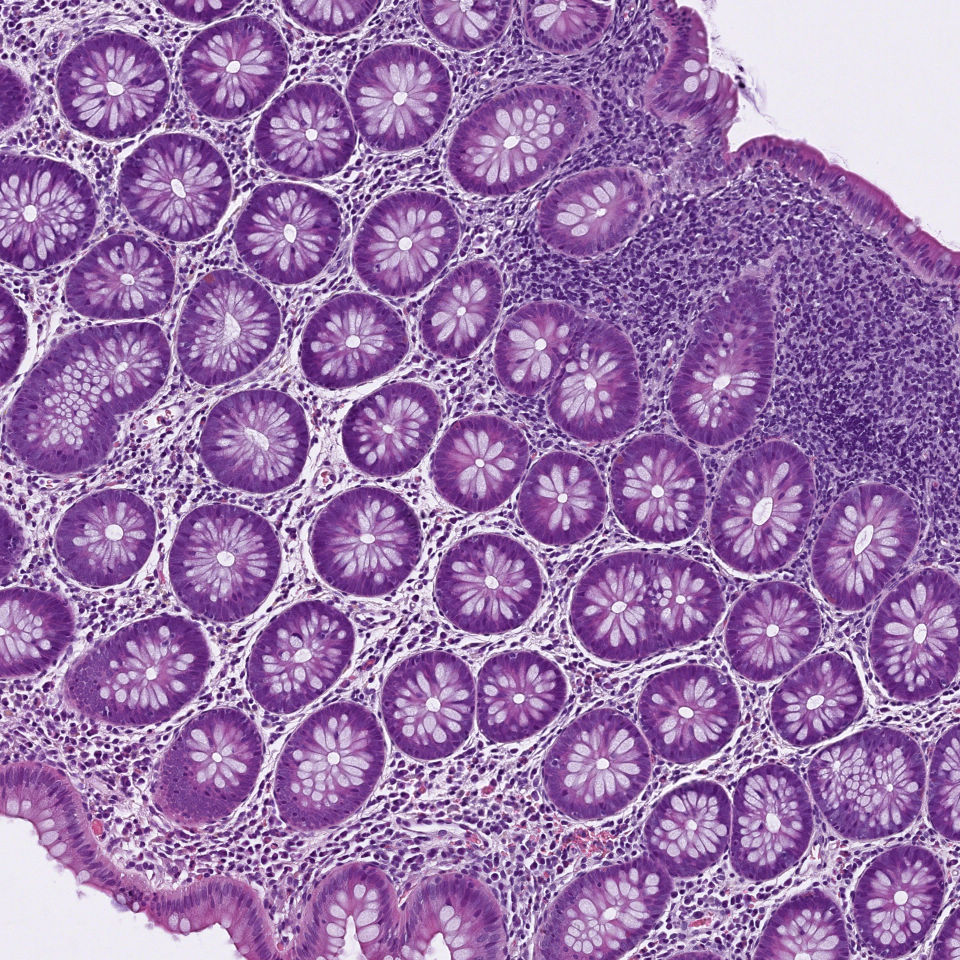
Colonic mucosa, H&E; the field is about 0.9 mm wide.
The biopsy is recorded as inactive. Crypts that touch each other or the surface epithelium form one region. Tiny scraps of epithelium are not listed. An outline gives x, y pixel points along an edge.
Epithelium:
0,64 0,132 25,116 28,108 28,93 19,76
125,33 87,40 58,69 59,101 67,118 78,130 103,141 136,135 153,123 171,92 158,51
158,0 175,17 195,23 218,18 243,0
258,16 205,30 182,55 183,87 205,114 225,121 248,114 285,79 288,50 275,27
446,68 414,45 383,48 353,74 346,90 351,112 334,89 300,83 263,114 255,132 257,150 276,171 313,180 334,174 349,161 356,127 375,149 415,149 444,123 453,92
280,0 285,11 300,25 329,36 361,25 380,1
421,17 437,39 470,52 500,38 514,0 421,0
587,97 565,86 529,85 488,101 454,135 448,153 452,176 467,192 507,196 534,184 578,142 592,115
525,26 532,40 562,55 579,52 604,34 613,0 527,0
651,0 670,33 671,49 664,68 647,76 645,94 654,112 686,121 692,130 681,167 685,181 708,188 729,180 752,163 778,163 820,187 854,218 883,234 927,278 959,283 959,251 927,233 879,188 814,148 769,134 731,151 728,132 739,108 736,83 711,65 707,30 694,10 679,7 675,0
0,153 0,259 29,272 64,261 93,232 98,206 91,186 65,163
141,238 112,236 70,273 65,292 80,314 144,321 91,327 63,338 23,383 7,413 6,438 36,470 64,476 100,464 113,447 120,418 167,384 170,346 145,319 169,304 176,274 168,256
160,134 126,160 119,194 143,227 174,242 194,241 212,232 225,214 233,186 230,171 206,140
268,184 255,192 234,232 236,248 246,264 263,277 297,285 314,278 332,258 342,233 340,212 333,199 320,190 288,182
434,193 393,194 365,218 353,262 369,286 393,297 418,292 450,260 461,227 451,205
636,173 626,169 595,171 570,179 540,208 538,228 542,237 555,248 579,257 613,248 633,232 646,208 647,192
0,286 0,388 19,369 29,342 25,314 12,295
230,270 212,272 195,286 178,323 180,364 209,387 250,373 272,353 282,330 269,293
374,296 336,297 311,318 301,342 301,366 310,381 329,390 346,389 401,362 409,348 406,327
430,389 414,382 386,385 356,403 342,426 342,443 351,463 380,477 415,467 433,442 442,414
481,260 455,269 425,304 420,331 426,345 438,354 463,358 477,349 494,327 503,286 499,274
511,317 495,347 505,386 525,395 548,390 551,418 580,440 605,442 635,425 641,384 621,333 554,302 531,303
756,277 735,283 699,317 673,381 671,412 681,430 703,444 721,446 742,435 767,400 776,356 774,304
0,507 0,581 2,578 6,577 17,565 25,543 19,525 11,517 10,514
126,489 108,489 83,499 58,526 55,543 60,560 84,584 121,584 150,556 157,531 154,513
204,505 179,526 169,554 170,580 194,612 219,623 236,622 269,596 280,574 281,545 257,514 235,505
235,393 220,401 207,418 200,439 202,460 221,483 252,494 269,494 293,484 310,449 303,410 291,397 272,389
367,486 345,492 324,509 311,552 327,583 372,598 395,590 420,560 423,535 416,514 400,496
490,415 470,416 456,423 442,439 432,463 439,494 468,512 483,513 499,507 511,496 527,465 529,450 521,432
553,452 531,470 520,494 519,516 527,531 540,542 569,545 598,526 605,514 607,495 591,462 567,452
651,435 632,442 619,455 611,473 612,501 618,518 632,534 651,543 668,544 687,538 706,508 705,476 697,456 684,443 666,435
783,441 743,454 720,487 711,537 717,554 738,571 772,571 792,558 814,508 814,478 806,457
891,486 865,484 850,491 819,533 812,555 814,578 825,598 842,610 857,610 878,595 919,538 921,524 912,501
64,598 24,587 0,591 0,679 47,668 73,640 75,618
204,635 178,616 139,621 76,663 64,678 65,699 85,716 118,726 165,722 205,682 211,653
327,603 295,604 259,636 248,681 255,699 266,709 279,714 298,711 331,688 349,665 356,642 354,628
498,533 476,534 458,542 441,563 436,580 438,604 445,616 476,635 498,635 523,625 542,593 540,569 531,553
573,595 577,637 594,655 617,662 704,639 724,607 717,580 700,563 639,551 603,559
796,586 765,583 748,592 735,606 725,643 732,666 743,676 757,682 778,677 805,658 819,640 822,619 817,606
940,570 905,580 882,603 870,634 875,672 891,694 908,702 931,699 959,671 959,585
0,765 0,815 28,821 49,856 80,885 105,894 117,908 143,913 169,933 185,936 218,924 245,959 337,959 345,952 352,922 367,959 425,959 438,934 450,959 503,958 504,919 479,881 460,873 430,877 400,911 388,880 365,862 333,872 315,892 298,936 289,947 280,947 259,897 247,884 215,876 155,888 147,876 122,870 103,852 80,795 63,773 41,762
237,709 203,713 186,725 163,756 154,801 172,821 198,826 232,813 252,792 265,748 256,725
360,705 323,708 287,742 274,796 282,818 295,828 316,832 345,821 376,786 387,745 373,714
381,695 395,744 430,761 454,753 469,737 475,717 483,734 498,743 534,736 558,715 568,687 556,664 534,651 496,655 477,680 456,656 427,651 401,662
805,785 789,768 766,764 738,781 732,799 707,780 675,788 645,823 648,853 571,883 547,912 533,959 619,959 664,914 674,880 701,873 727,848 745,878 779,877 802,857 814,827
733,685 715,669 699,665 660,674 639,699 646,739 614,710 588,712 565,730 542,764 552,801 579,821 616,815 637,798 650,777 647,739 662,756 679,764 717,753 731,740 740,719
836,653 813,658 774,693 772,720 782,738 795,747 835,737 852,724 865,694 857,671
959,724 937,742 929,771 918,745 892,728 868,728 823,748 808,780 829,824 857,842 902,832 921,810 929,777 929,818 959,842
839,906 817,889 791,898 766,924 754,959 795,959 800,953 809,959 850,959
924,848 899,845 886,852 865,872 854,893 856,926 867,946 881,957 895,959 912,951 939,917 947,888 945,874 936,857
959,908 946,920 940,931 932,959 959,959
Epithelium makes up about 55% of the tissue, in 51 regions, 17 cut by the border.